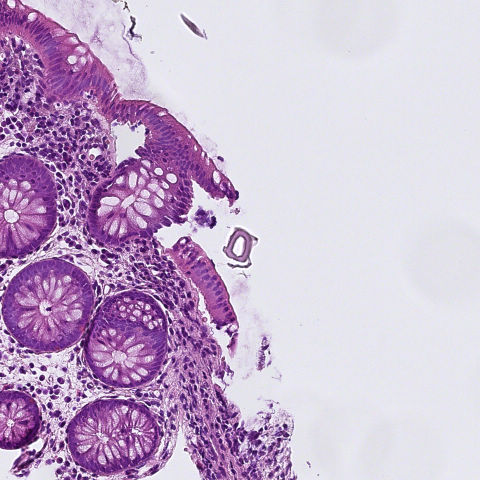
Colon biopsy, H&E, 10×.
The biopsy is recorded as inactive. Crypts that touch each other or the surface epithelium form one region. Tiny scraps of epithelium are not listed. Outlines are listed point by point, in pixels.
Epithelium makes up about 45% of the tissue, in 6 regions, 3 cut by the border.
Epithelium:
0,0 0,55 6,36 20,37 41,56 51,94 89,102 114,123 144,127 144,144 92,196 87,225 95,239 118,247 181,223 192,206 194,182 213,197 235,196 232,181 165,108 126,98 75,34 20,0
22,154 0,162 0,259 36,251 58,220 53,176 41,162
180,239 170,251 173,259 197,287 213,323 231,333 238,320 226,284 199,245 189,238
10,282 2,299 2,317 12,336 27,348 50,354 82,338 83,357 94,376 122,390 144,386 161,371 168,355 169,326 164,311 151,296 128,290 111,296 95,312 96,296 88,277 60,258 37,261
0,392 0,448 17,450 37,439 43,417 30,395 21,391
142,403 108,398 85,406 66,430 66,442 76,463 95,475 110,476 150,461 163,433 155,415